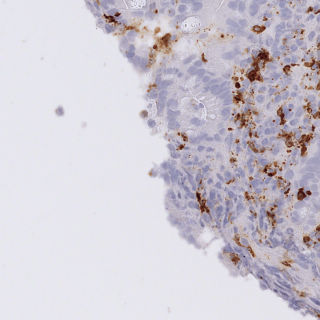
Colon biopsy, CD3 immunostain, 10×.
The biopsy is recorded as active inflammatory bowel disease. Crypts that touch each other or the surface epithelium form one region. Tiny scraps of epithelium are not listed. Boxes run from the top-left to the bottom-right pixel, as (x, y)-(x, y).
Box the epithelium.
(97, 0)-(270, 150)
(292, 126)-(319, 229)
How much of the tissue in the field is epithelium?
About 35%.